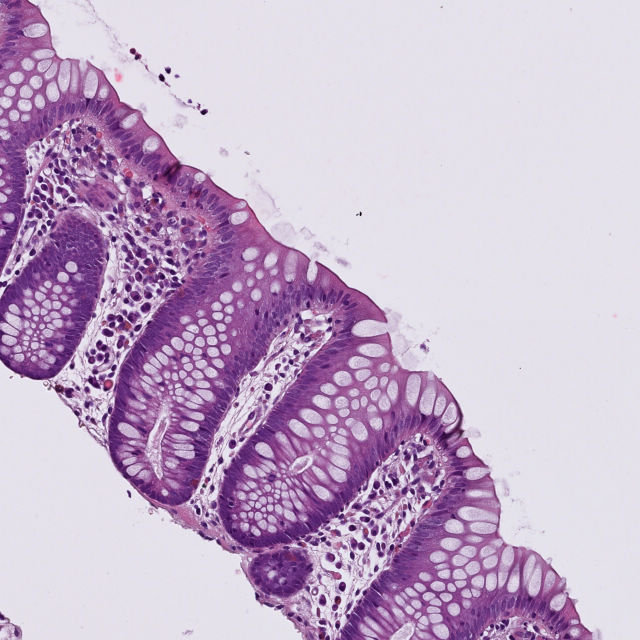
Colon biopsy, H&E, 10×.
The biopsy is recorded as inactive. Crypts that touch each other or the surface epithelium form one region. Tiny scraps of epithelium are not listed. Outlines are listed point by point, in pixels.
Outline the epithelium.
0,0 0,276 25,214 28,149 72,119 95,123 126,167 208,229 202,258 121,366 108,446 123,477 181,516 241,381 302,313 329,315 329,340 225,473 218,502 226,531 252,550 314,533 404,442 425,436 440,456 444,487 337,639 478,639 508,618 555,639 594,639 564,579 538,553 502,537 491,471 448,387 404,368 389,333 358,332 362,323 385,324 383,311 277,241 245,200 183,163 102,70 61,57 35,4
77,213 65,216 0,300 0,360 36,381 55,377 74,355 104,282 107,241
255,557 249,567 251,580 264,593 282,599 297,594 314,567 310,558 299,550 280,550
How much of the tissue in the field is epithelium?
About 65%.